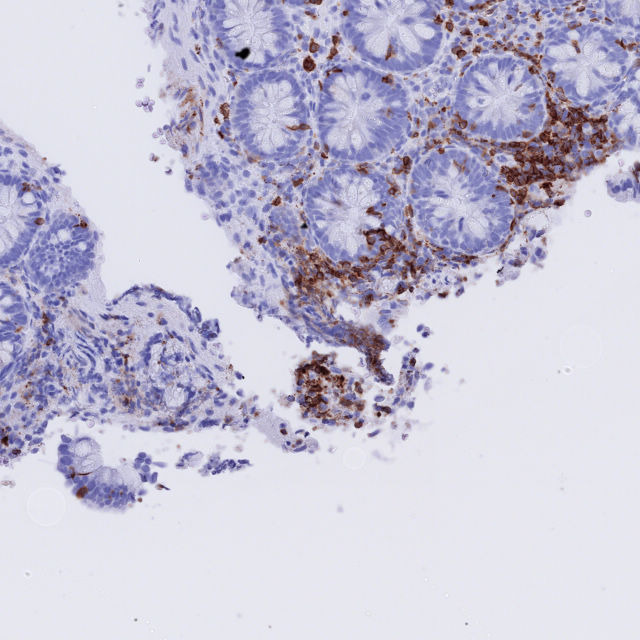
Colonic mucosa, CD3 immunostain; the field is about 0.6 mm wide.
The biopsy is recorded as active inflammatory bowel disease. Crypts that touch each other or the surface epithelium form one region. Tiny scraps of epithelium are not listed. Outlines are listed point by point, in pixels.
Epithelium:
212,0 208,19 214,42 236,70 249,74 232,103 231,124 256,162 293,159 308,136 311,114 297,77 280,68 294,47 284,7 304,8 325,0
433,0 342,1 342,34 369,65 325,73 315,122 322,149 338,164 308,187 303,208 320,250 339,264 378,258 403,231 400,187 365,164 405,140 411,97 393,75 423,70 439,55 445,25
439,0 448,8 463,13 482,11 498,0
471,65 454,89 453,110 461,126 493,142 535,136 547,118 536,69 524,60 498,55
556,29 541,54 549,82 574,103 596,104 614,95 609,128 622,151 639,150 639,59 632,62 621,39 600,24
602,0 604,11 609,20 622,28 639,32 639,0
0,172 0,268 18,262 29,251 31,279 49,294 87,281 100,260 99,237 89,220 64,210 46,228 44,193 15,174
432,153 413,170 408,186 418,228 433,241 468,255 486,254 504,244 515,225 509,189 464,150
639,162 636,162 627,170 620,170 615,176 604,182 608,196 617,202 633,201 639,203
0,281 0,385 17,369 26,355 26,331 29,324 24,296 16,287
157,334 142,348 142,386 153,403 170,412 182,414 190,408 196,385 194,365 188,353 174,337
406,299 391,298 382,304 378,311 378,326 383,333 390,334 395,330 399,319 408,312 410,303
61,437 56,450 57,471 76,499 99,511 126,511 144,494 143,488 104,463 101,447 88,434
Epithelium makes up about 40% of the tissue, in 13 regions, 8 cut by the border.